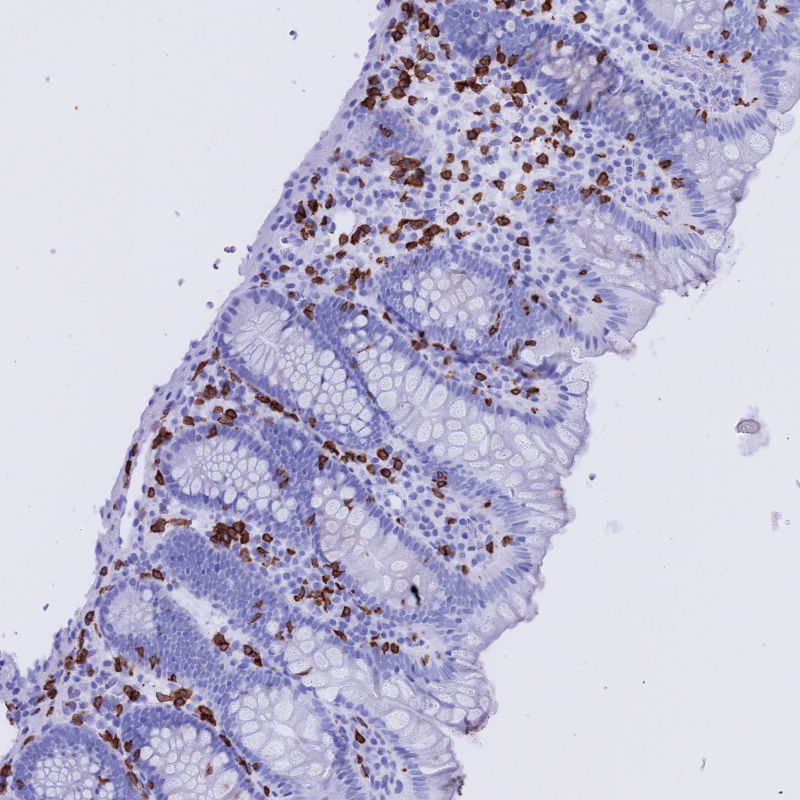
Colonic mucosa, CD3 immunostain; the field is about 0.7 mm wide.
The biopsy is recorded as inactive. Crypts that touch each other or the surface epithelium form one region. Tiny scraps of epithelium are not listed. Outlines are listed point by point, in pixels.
Epithelium:
(799, 0) (779, 0) (768, 15) (747, 0) (632, 0) (662, 42) (749, 77) (749, 104) (717, 116) (656, 89) (571, 26) (477, 0) (445, 9) (441, 32) (461, 58) (503, 65) (572, 121) (640, 145) (686, 216) (680, 225) (654, 223) (576, 175) (534, 182) (522, 203) (551, 260) (589, 294) (594, 312) (585, 320) (539, 301) (508, 269) (457, 243) (403, 255) (371, 276) (376, 304) (423, 344) (519, 369) (545, 384) (541, 406) (496, 399) (438, 371) (379, 316) (334, 294) (300, 308) (274, 288) (248, 286) (222, 306) (213, 337) (232, 373) (341, 449) (371, 453) (399, 442) (426, 478) (496, 524) (502, 548) (478, 576) (454, 570) (347, 464) (283, 420) (266, 418) (257, 433) (202, 424) (165, 450) (159, 473) (178, 503) (312, 550) (371, 613) (418, 629) (431, 643) (420, 654) (348, 644) (255, 563) (192, 528) (172, 531) (160, 560) (277, 671) (232, 665) (154, 580) (129, 576) (105, 589) (97, 631) (132, 670) (199, 694) (278, 799) (370, 799) (334, 708) (387, 741) (406, 799) (462, 792) (467, 777) (451, 736) (480, 732) (495, 710) (481, 653) (536, 617) (552, 537) (573, 521) (561, 479) (572, 475) (592, 433) (592, 382) (579, 371) (587, 357) (632, 355) (664, 291) (687, 297) (722, 269) (719, 254) (731, 251) (748, 183) (799, 100)
(355, 127) (357, 148) (368, 160) (411, 157) (427, 144) (424, 135) (406, 113) (387, 105) (370, 110)
(13, 769) (18, 799) (146, 799) (117, 753) (83, 725) (59, 724) (33, 738)
(118, 719) (123, 747) (155, 799) (269, 799) (197, 717) (150, 704)
Epithelium makes up about 60% of the tissue, in 4 regions, 3 cut by the border.